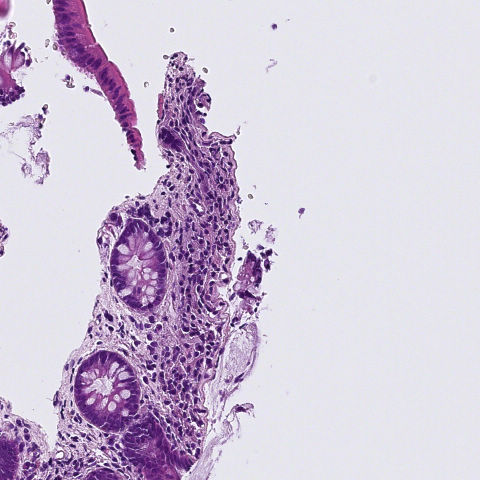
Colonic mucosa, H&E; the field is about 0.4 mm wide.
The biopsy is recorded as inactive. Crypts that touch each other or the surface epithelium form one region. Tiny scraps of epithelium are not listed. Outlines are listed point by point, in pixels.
Epithelium:
23,43 17,48 13,45 0,52 0,102 5,104 16,100 23,93 22,88 11,78 13,71 31,64 32,60 21,49
51,0 61,50 80,71 98,84 126,136 136,164 139,165 144,158 143,140 136,126 138,119 134,102 120,70 95,40 83,0
130,220 112,250 112,284 126,305 138,313 148,314 155,311 164,299 169,264 165,248 154,230 140,220
90,356 78,368 73,384 75,402 83,416 108,432 129,426 123,451 146,479 182,479 192,465 188,456 169,443 153,418 133,422 142,392 134,367 112,351
0,439 0,479 15,479 21,458 19,446 12,439
Epithelium makes up about 25% of the tissue, in 5 regions, 4 cut by the border.